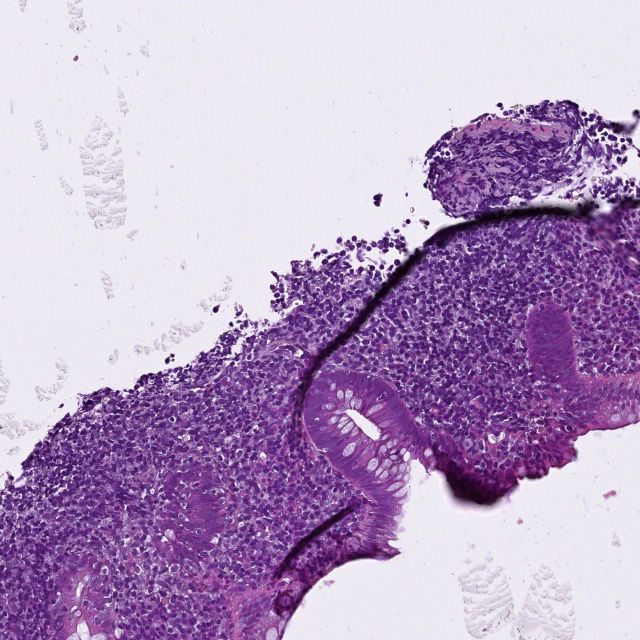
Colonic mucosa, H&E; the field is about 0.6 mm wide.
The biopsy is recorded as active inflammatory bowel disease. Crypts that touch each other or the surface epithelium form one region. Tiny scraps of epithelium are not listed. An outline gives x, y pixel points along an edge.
Epithelium makes up about 20% of the tissue, in 5 regions, 3 cut by the border.
Epithelium:
328,371 305,388 306,428 368,498 365,515 335,562 386,560 396,552 390,542 408,495 411,461 448,478 466,478 472,469 463,445 420,426 386,382 355,371
554,304 542,305 531,314 528,346 537,378 562,409 558,420 538,442 522,447 509,458 495,487 500,493 512,490 521,480 539,479 551,468 568,464 575,457 579,437 639,422 639,374 612,379 581,375 572,329 563,310
203,462 177,467 157,501 153,541 159,555 174,564 211,547 224,527 229,495 217,470
73,560 59,574 50,594 49,621 54,639 82,639 80,624 87,628 87,639 124,639 117,633 100,563 89,556
311,584 297,576 246,598 236,618 237,639 282,639